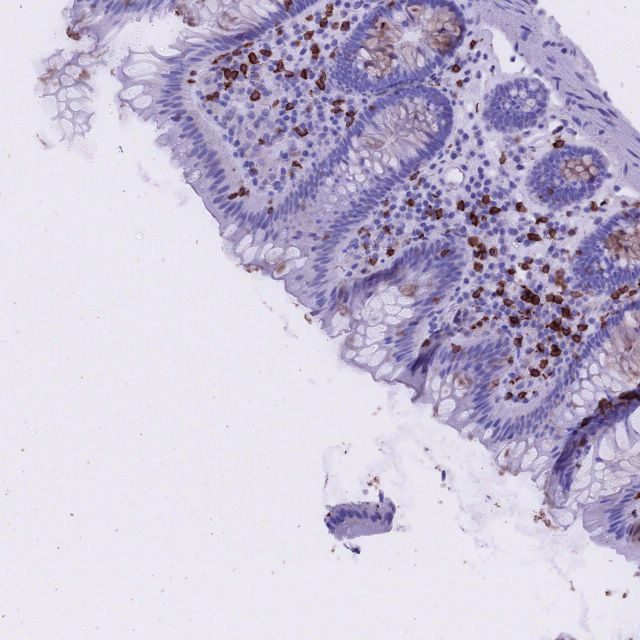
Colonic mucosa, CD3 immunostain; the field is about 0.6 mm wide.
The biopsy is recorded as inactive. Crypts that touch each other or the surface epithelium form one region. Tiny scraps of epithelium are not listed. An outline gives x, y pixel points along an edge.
Epithelium:
71,0 67,35 88,39 90,50 58,55 46,70 58,91 67,93 72,128 90,128 92,114 83,106 95,92 94,69 107,66 113,54 106,48 108,37 143,18 178,18 184,31 170,46 176,52 162,55 151,48 155,70 146,77 130,73 137,54 130,51 117,72 117,96 156,126 156,142 170,151 215,219 229,253 245,269 281,281 321,330 342,338 339,354 346,364 392,389 402,385 444,424 480,443 500,471 528,474 551,509 570,513 595,543 635,562 639,578 639,299 600,324 541,400 510,407 500,396 513,356 507,334 495,331 463,343 423,334 464,277 463,238 419,243 366,277 337,274 339,254 358,226 430,164 452,134 450,100 422,82 463,43 466,19 455,3 397,0 364,18 336,50 332,77 341,89 382,97 301,179 269,201 244,185 219,133 197,109 192,82 218,55 323,0
542,82 520,77 499,84 485,98 482,118 499,133 536,128 550,105 550,92
599,150 586,145 565,145 545,154 526,177 525,192 529,200 560,211 594,196 610,176 608,162
639,208 613,215 579,243 571,268 576,285 584,292 609,293 639,278
395,508 389,501 347,503 336,506 325,525 337,539 385,533 391,528
Epithelium makes up about 55% of the tissue, in 5 regions, 2 cut by the border.